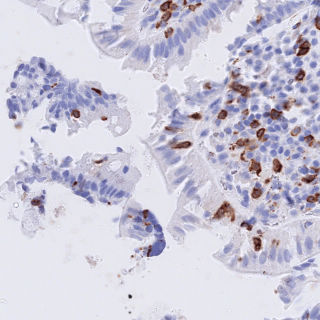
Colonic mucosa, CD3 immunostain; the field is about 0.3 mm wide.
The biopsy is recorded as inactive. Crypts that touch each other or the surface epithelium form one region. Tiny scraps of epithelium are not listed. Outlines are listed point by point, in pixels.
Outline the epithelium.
(14, 72) (6, 102) (12, 118) (27, 114) (47, 99) (47, 120) (65, 120) (72, 132) (96, 119) (107, 122) (108, 129) (115, 136) (121, 136) (130, 128) (130, 112) (125, 106) (118, 106) (119, 102) (125, 102) (125, 98) (118, 93) (106, 92) (95, 81) (80, 83) (68, 79) (42, 57) (21, 63)
(32, 0) (32, 7) (37, 8) (44, 18) (57, 26) (62, 25) (67, 19) (75, 19) (83, 24) (86, 22) (90, 10) (89, 0) (78, 0) (79, 7) (75, 12) (65, 12) (63, 10) (63, 6) (69, 0) (61, 0) (61, 4) (57, 8) (47, 6) (43, 3) (45, 0)
(88, 28) (92, 41) (102, 54) (112, 58) (126, 56) (122, 65) (124, 69) (147, 70) (155, 79) (164, 81) (169, 68) (174, 64) (180, 69) (187, 65) (192, 50) (207, 38) (210, 31) (219, 32) (222, 17) (229, 21) (230, 14) (237, 12) (243, 2) (211, 0) (177, 25) (140, 39) (135, 24) (144, 0) (106, 0) (113, 13) (110, 27) (106, 29) (104, 22) (94, 22)
(163, 84) (156, 91) (157, 110) (151, 113) (156, 120) (151, 128) (163, 122) (163, 115) (169, 122) (142, 142) (158, 166) (169, 194) (184, 183) (166, 229) (180, 242) (186, 231) (197, 227) (210, 230) (215, 222) (235, 225) (229, 242) (214, 257) (238, 273) (286, 273) (276, 289) (286, 308) (307, 282) (319, 282) (318, 271) (313, 270) (312, 279) (304, 274) (317, 266) (314, 256) (319, 253) (319, 219) (301, 219) (278, 228) (278, 224) (254, 223) (225, 197) (231, 194) (218, 189) (194, 147) (192, 135) (204, 109) (223, 91) (224, 84) (210, 79) (195, 82) (191, 76) (184, 81) (187, 91) (181, 93)
(246, 35) (258, 35) (274, 24) (280, 24) (286, 18) (295, 16) (312, 0) (257, 0) (255, 15) (246, 27)
(9, 181) (23, 188) (34, 182) (57, 183) (89, 204) (120, 204) (123, 211) (118, 218) (119, 232) (139, 241) (153, 237) (140, 248) (144, 256) (157, 257) (167, 247) (163, 226) (156, 215) (132, 198) (132, 192) (141, 174) (131, 165) (131, 155) (128, 152) (100, 157) (86, 154) (77, 160) (73, 167) (73, 159) (70, 156) (65, 156) (60, 161) (51, 154) (44, 157) (37, 147) (33, 151) (34, 161) (24, 163) (24, 169) (17, 170)
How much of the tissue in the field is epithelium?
About 55%.